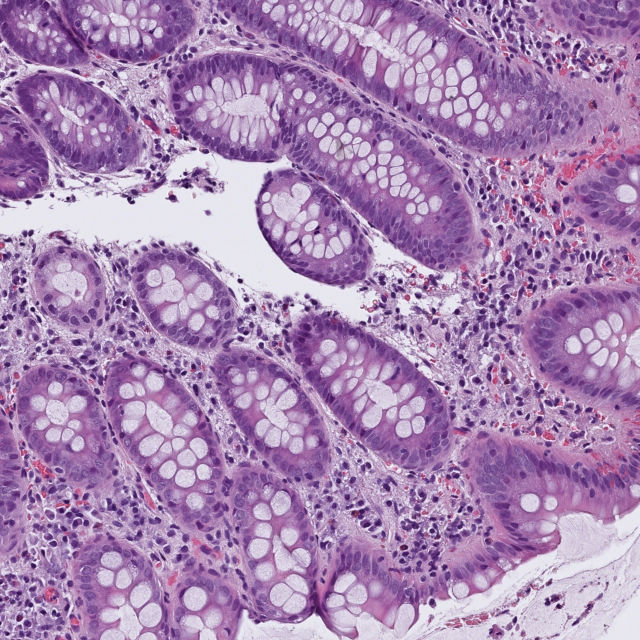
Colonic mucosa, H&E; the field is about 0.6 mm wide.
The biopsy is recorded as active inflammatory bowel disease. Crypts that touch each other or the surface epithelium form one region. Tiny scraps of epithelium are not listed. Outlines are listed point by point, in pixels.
Epithelium makes up about 60% of the tissue, in 11 regions, 5 cut by the border.
Epithelium:
0,105 1,197 19,201 47,186 50,166 31,126 80,171 110,175 139,160 142,144 128,114 102,90 69,75 33,74 18,85 29,125
0,7 0,32 29,61 61,68 81,65 92,54 150,62 173,51 197,23 186,0 6,0
639,0 539,0 546,27 591,43 628,46 634,56 627,111 636,141 587,168 571,194 590,226 634,252 637,268 618,283 556,294 523,330 535,372 621,422 619,439 572,455 497,434 476,436 462,448 460,462 486,504 494,535 424,581 401,576 370,542 343,538 321,587 318,542 298,493 260,467 236,475 231,505 254,607 195,566 179,579 171,607 144,555 96,537 72,569 84,639 121,629 121,619 108,620 107,613 129,608 139,616 149,606 159,610 158,621 142,623 134,638 123,639 201,639 205,629 215,639 237,639 244,613 258,624 299,624 314,615 337,636 355,639 355,630 340,626 340,613 368,614 392,629 400,610 410,607 416,623 421,605 435,608 438,601 484,594 510,571 554,551 563,517 586,514 609,524 639,505 639,365 628,353 639,330
175,72 169,107 198,144 229,160 286,158 299,168 269,173 255,202 263,237 295,273 341,288 361,282 373,261 367,239 321,182 421,265 448,273 478,265 483,246 453,169 327,77 238,51
218,0 243,27 477,154 524,160 614,128 595,87 553,82 527,63 492,55 414,2; excluding 366,37 371,33 377,33 382,40 385,41 389,46 396,49 400,54 404,56 404,58 395,60 391,57 386,57 375,47 366,45 364,43
49,247 34,268 36,292 54,321 74,332 85,331 103,309 105,279 95,260 85,252 66,246; excluding 53,279 57,275 79,273 85,280 86,290 84,293 77,288 73,291 62,291 54,285
144,255 133,270 133,286 154,327 181,346 219,350 212,369 220,398 251,444 299,482 322,478 333,460 323,419 282,367 230,345 238,314 226,285 179,250
35,368 17,391 18,420 24,436 40,459 81,486 99,487 108,480 115,459 95,396 82,379 66,369
116,361 106,398 124,449 180,524 210,529 220,515 225,465 209,419 152,359 137,354; excluding 149,403 155,404 170,416 172,427 167,434 162,433 151,423 148,416
297,323 290,338 305,379 381,460 422,470 451,453 456,432 443,396 396,348 328,314; excluding 376,383 380,382 384,386 388,387 390,391 396,396 397,402 386,408 379,408 376,401 371,398 371,394 376,389
0,408 0,553 7,553 18,546 26,528 26,477 14,436